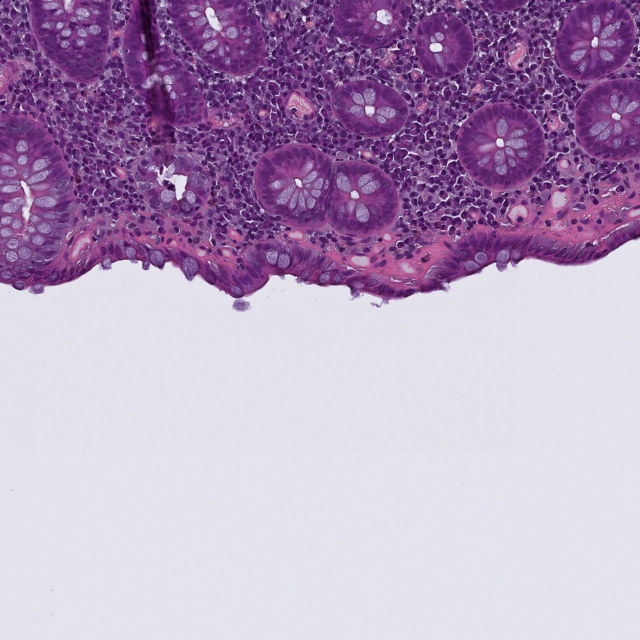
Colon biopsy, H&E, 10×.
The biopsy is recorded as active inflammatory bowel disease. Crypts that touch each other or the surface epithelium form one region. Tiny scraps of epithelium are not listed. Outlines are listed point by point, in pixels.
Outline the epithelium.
0,119 0,283 18,290 71,282 96,266 131,261 159,268 172,263 189,277 201,277 236,299 256,292 272,276 289,275 309,285 348,287 357,294 388,301 443,290 490,265 502,267 523,260 566,267 586,265 639,239 639,219 605,237 577,241 528,231 477,230 451,243 441,258 413,280 356,271 317,249 280,240 259,243 231,263 220,263 181,248 169,249 117,234 100,238 68,258 64,245 73,229 76,208 63,158 34,121 17,114
29,0 35,35 53,62 80,82 96,80 107,56 112,0
140,0 124,35 125,62 132,84 162,121 178,126 196,124 207,112 203,96 192,76 162,42 154,3
167,0 176,28 204,61 239,76 258,66 265,38 246,0
334,96 338,118 359,134 388,136 398,131 408,118 407,107 397,93 373,81 352,82
336,5 335,26 342,36 357,45 378,49 403,36 411,14 405,0 339,0
431,16 417,29 416,56 422,68 439,78 447,78 461,71 468,63 474,48 473,40 466,27 456,18 446,15
492,105 473,115 463,126 457,149 475,179 491,188 505,190 526,181 537,171 544,158 545,140 537,122 523,110
474,0 494,12 506,12 516,9 528,0
613,0 588,3 561,28 556,57 570,75 596,79 626,62 635,41 635,28 628,12
637,81 617,80 599,85 578,107 577,133 586,150 593,155 610,160 639,156
149,153 137,164 135,179 152,208 176,218 189,217 201,209 209,194 206,171 168,147
260,162 255,179 260,200 288,225 300,229 330,226 347,234 377,235 398,212 395,187 381,171 363,162 334,162 300,145
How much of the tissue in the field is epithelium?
About 45%.